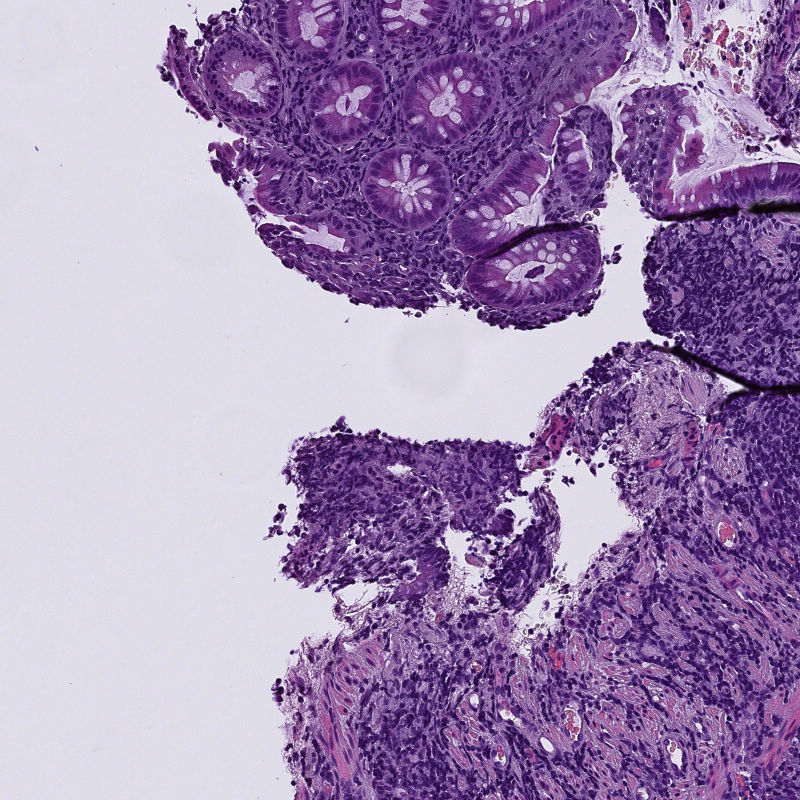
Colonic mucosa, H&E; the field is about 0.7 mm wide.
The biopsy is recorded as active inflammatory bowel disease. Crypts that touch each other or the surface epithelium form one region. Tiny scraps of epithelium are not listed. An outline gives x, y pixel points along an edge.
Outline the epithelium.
171,25 169,27 164,65 175,73 184,98 202,117 210,120 212,115 203,101 189,69 189,58 186,52 187,33 184,29
221,38 203,66 206,96 224,112 241,118 271,115 283,93 277,61 263,43 245,34
273,0 276,34 288,58 303,65 328,59 336,50 343,29 341,0
366,63 351,61 332,69 309,98 307,115 317,133 330,143 349,143 376,125 384,81
373,17 383,37 407,48 434,36 454,0 374,0
491,63 464,53 422,68 402,99 404,123 411,135 430,146 445,146 473,131 495,103 497,73
799,164 770,161 677,186 675,179 699,168 704,155 694,97 677,85 635,91 618,116 622,139 616,146 612,120 591,105 590,99 625,62 638,21 631,0 608,0 622,17 622,25 576,61 545,94 532,135 536,143 519,154 488,189 461,207 451,227 452,238 460,250 475,257 467,281 491,305 532,310 561,304 585,290 601,264 601,248 594,235 577,224 514,225 510,217 531,202 548,175 546,157 550,155 564,187 577,197 588,198 601,190 636,147 638,114 645,104 660,104 668,111 650,205 661,218 742,208 775,197 799,204
472,15 483,38 506,45 539,32 586,0 533,0 521,5 516,0 473,0
676,0 653,0 656,6 645,8 649,16 650,34 659,45 666,44 669,40 666,26 671,19 671,9 677,5
209,145 208,150 216,154 210,162 212,169 221,175 225,184 231,182 239,184 241,179 250,173 255,180 254,193 257,201 265,210 289,223 317,232 324,230 341,241 339,248 329,249 294,237 283,225 265,223 257,230 267,246 274,249 297,248 312,254 321,253 341,262 357,253 360,235 349,222 332,211 301,213 295,209 297,183 305,168 295,158 290,158 278,149 256,148 246,144 242,138 231,144
395,148 370,166 364,194 381,216 401,227 417,229 433,222 445,209 448,180 440,164 428,155
503,504 489,519 488,528 492,533 498,535 500,538 507,539 512,534 512,525 516,519 516,516 511,508
446,550 434,543 419,548 416,553 417,577 410,583 397,586 388,602 393,605 429,597 445,587 451,571
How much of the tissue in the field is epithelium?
About 20%.